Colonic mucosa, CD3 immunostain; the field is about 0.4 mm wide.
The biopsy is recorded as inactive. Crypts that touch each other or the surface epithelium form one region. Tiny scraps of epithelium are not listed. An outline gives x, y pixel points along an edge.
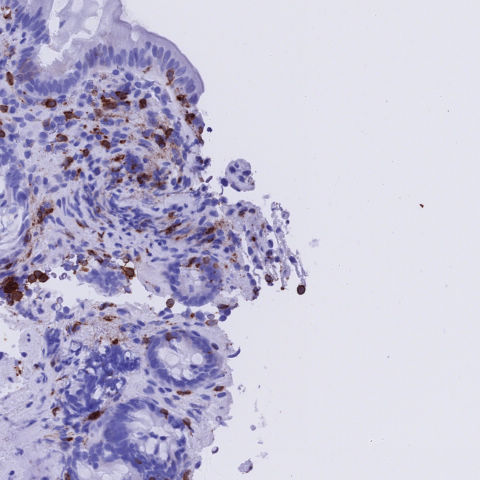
Epithelium:
0,125 0,272 25,256 32,231 32,215 22,169 10,152
0,0 0,21 17,33 16,92 56,100 98,72 129,71 162,87 205,141 201,73 171,39 127,19 122,0
171,261 167,266 167,283 173,299 184,307 202,308 212,304 225,289 225,272 213,258 188,255
47,330 42,342 59,377 56,406 61,415 77,418 99,412 123,392 137,364 132,349 118,340 98,343 59,329
85,274 83,277 84,283 104,297 118,296 125,290 127,284 127,277 124,270 116,264 103,265
150,340 150,365 156,376 172,390 195,390 224,375 224,356 202,332 193,329 164,330
191,424 154,398 130,398 116,406 98,440 68,458 64,479 180,479 191,461
Epithelium makes up about 35% of the tissue, in 7 regions, 3 cut by the border.